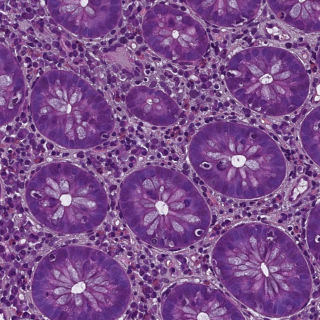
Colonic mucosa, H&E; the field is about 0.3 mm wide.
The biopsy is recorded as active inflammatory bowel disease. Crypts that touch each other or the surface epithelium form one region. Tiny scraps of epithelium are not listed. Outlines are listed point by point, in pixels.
Epithelium:
0,44 1,126 11,122 18,114 23,102 26,81 21,66 13,54
41,77 30,99 30,114 41,133 71,150 91,149 108,139 115,122 100,91 73,72 54,70
47,0 52,17 64,28 85,39 108,33 117,25 122,13 121,0
127,94 128,110 147,123 166,127 173,124 179,115 179,107 171,95 154,85 138,86
146,14 144,37 158,54 171,61 190,64 207,53 210,45 207,34 182,10 172,5 157,5
185,0 201,18 222,27 234,26 253,19 262,1
189,148 192,166 208,185 228,197 259,198 276,190 284,180 287,165 279,147 255,127 219,121 205,126
234,56 227,65 226,83 240,102 266,116 278,117 296,110 307,98 310,80 293,54 261,46
267,0 276,16 287,25 308,34 319,32 319,0
305,119 301,126 301,142 305,151 313,161 319,166 319,107
33,177 26,187 27,205 46,228 64,235 83,234 105,218 109,207 106,193 97,178 86,171 57,162
40,263 31,297 50,319 116,319 129,304 129,280 120,265 99,250 72,245
125,180 119,194 120,212 139,239 162,250 178,250 205,236 210,211 179,172 151,165
229,231 213,251 226,288 261,314 281,318 298,311 310,298 312,284 295,243 269,224 244,224
319,204 312,211 307,224 308,245 319,264
162,306 162,319 245,319 222,292 196,282 177,286
Epithelium makes up about 55% of the tissue, in 16 regions, 9 cut by the border.